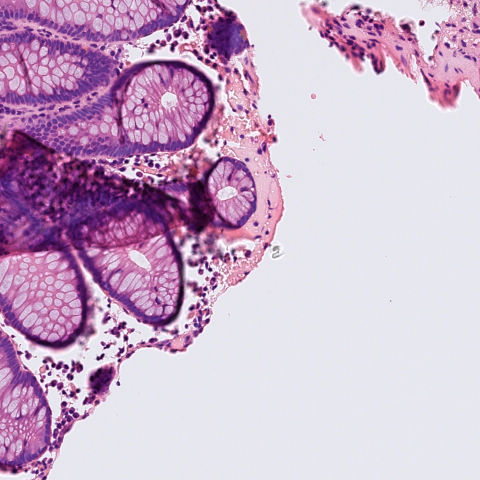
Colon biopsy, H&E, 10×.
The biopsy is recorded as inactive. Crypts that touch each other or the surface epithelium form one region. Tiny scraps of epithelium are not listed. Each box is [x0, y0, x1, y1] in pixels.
Epithelium:
[0, 59, 259, 351]
[0, 30, 114, 108]
[0, 0, 192, 44]
[206, 15, 249, 59]
[0, 328, 53, 473]
Epithelium makes up about 55% of the tissue, in 5 regions, 4 cut by the border.